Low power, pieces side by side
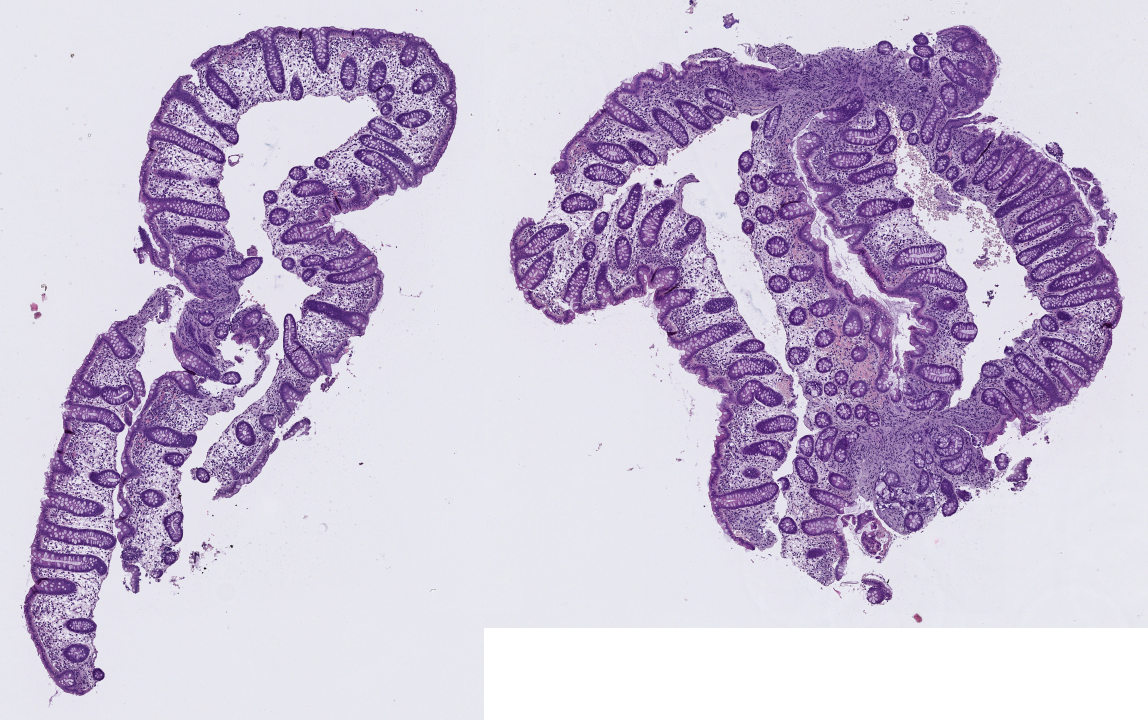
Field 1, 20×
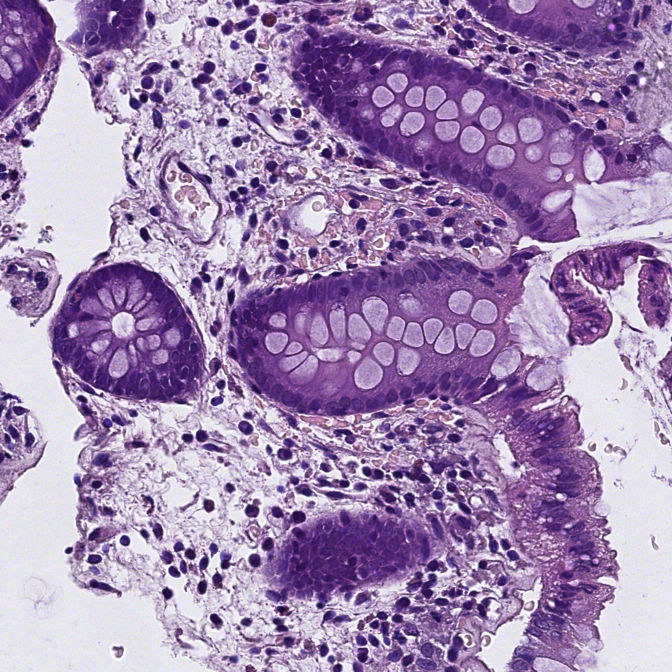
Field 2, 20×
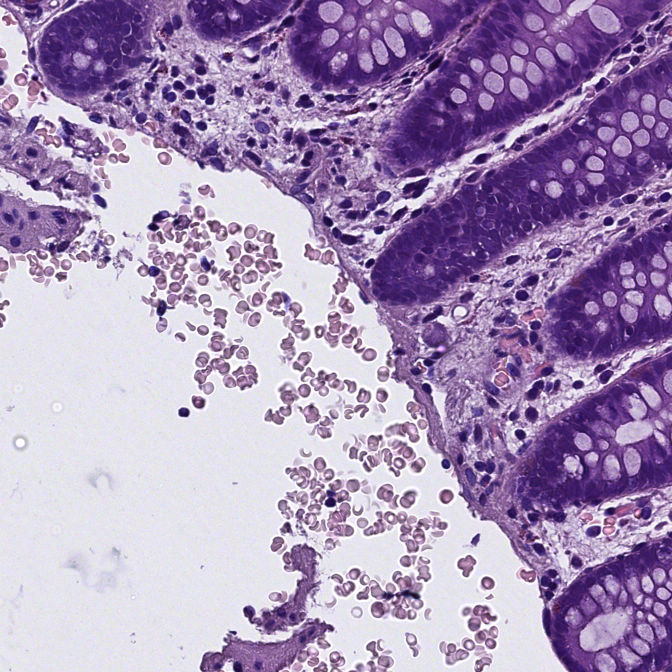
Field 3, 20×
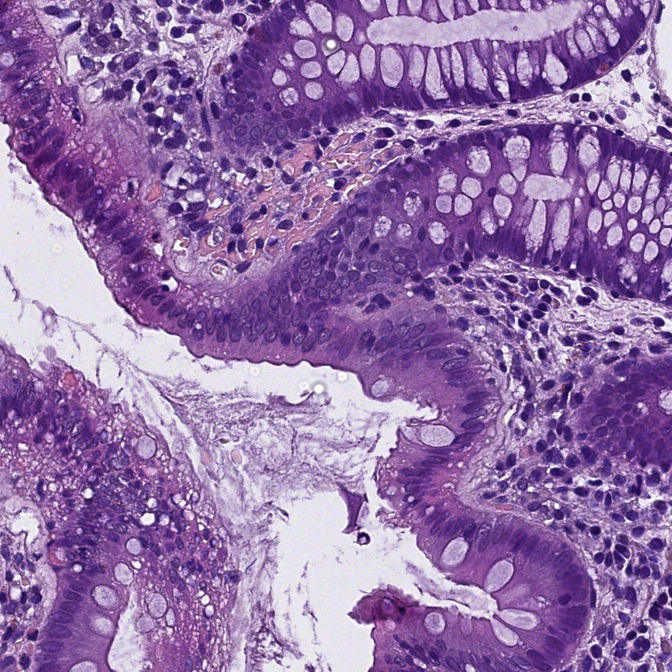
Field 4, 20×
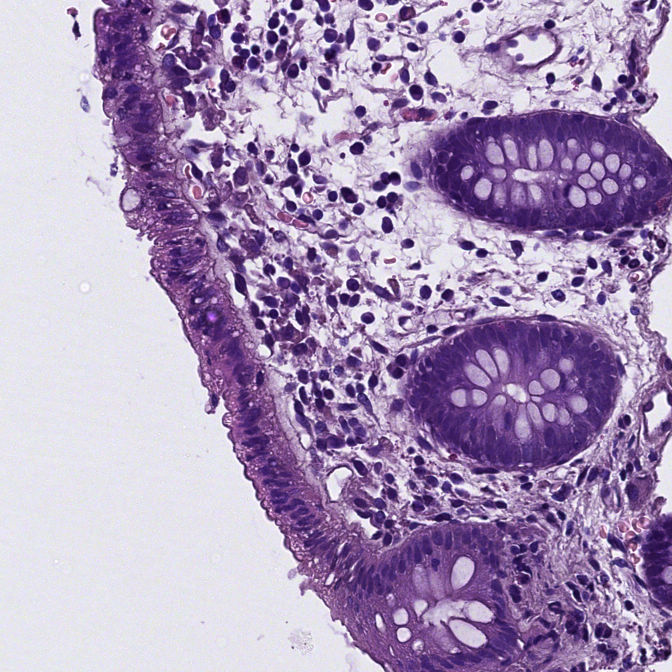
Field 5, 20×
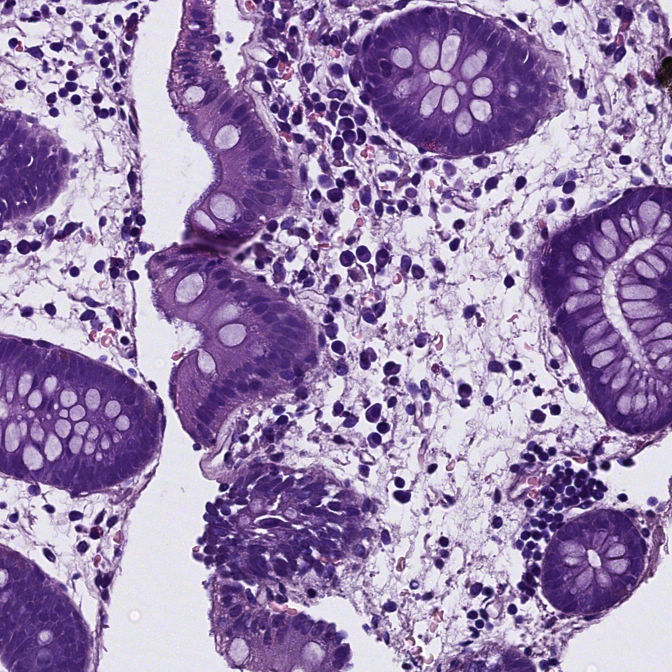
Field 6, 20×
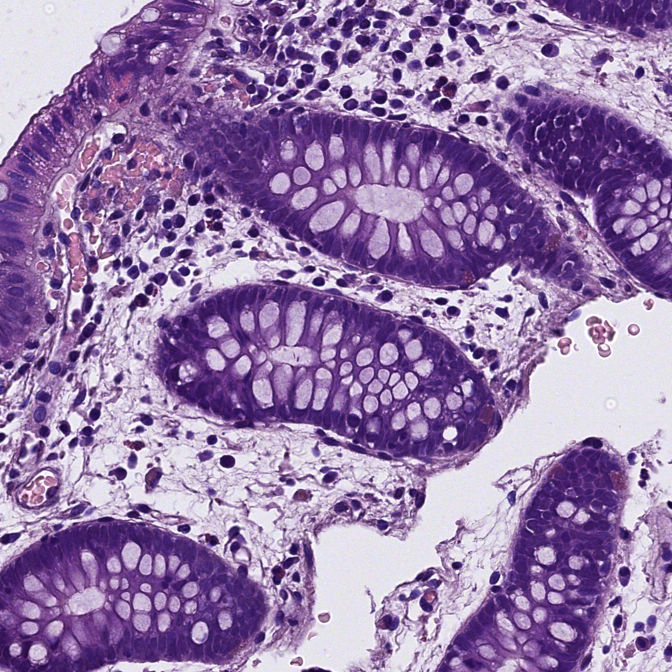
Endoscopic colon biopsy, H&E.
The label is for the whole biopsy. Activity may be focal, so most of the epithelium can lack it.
No active colitis: no neutrophils within the epithelium.